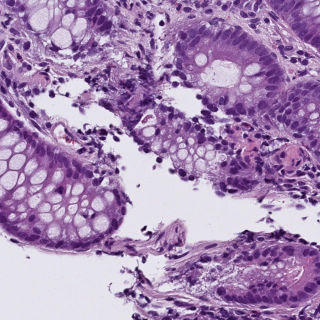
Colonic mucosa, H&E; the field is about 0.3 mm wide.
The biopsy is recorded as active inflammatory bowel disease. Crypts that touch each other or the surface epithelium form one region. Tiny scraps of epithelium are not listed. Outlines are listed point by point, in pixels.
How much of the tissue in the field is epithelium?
About 50%.
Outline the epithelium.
(0, 99) (0, 227) (49, 251) (99, 246) (124, 220) (121, 191) (29, 130)
(0, 0) (27, 33) (57, 57) (64, 52) (77, 58) (94, 56) (125, 33) (104, 0)
(126, 117) (133, 140) (146, 153) (169, 159) (170, 172) (182, 180) (206, 179) (212, 188) (229, 195) (256, 185) (255, 171) (245, 154) (174, 108) (150, 99)
(177, 28) (174, 73) (182, 86) (195, 90) (214, 112) (261, 117) (296, 137) (319, 162) (319, 82) (302, 80) (286, 89) (274, 54) (239, 27) (195, 20); excluding (203, 76) (213, 71) (215, 62) (225, 67) (233, 66) (238, 70) (236, 77) (229, 85) (225, 86) (215, 85) (209, 81) (205, 81)
(266, 0) (290, 30) (319, 53) (319, 0)
(319, 252) (308, 246) (277, 245) (209, 254) (189, 263) (180, 277) (183, 286) (198, 298) (230, 305) (294, 308) (319, 291)